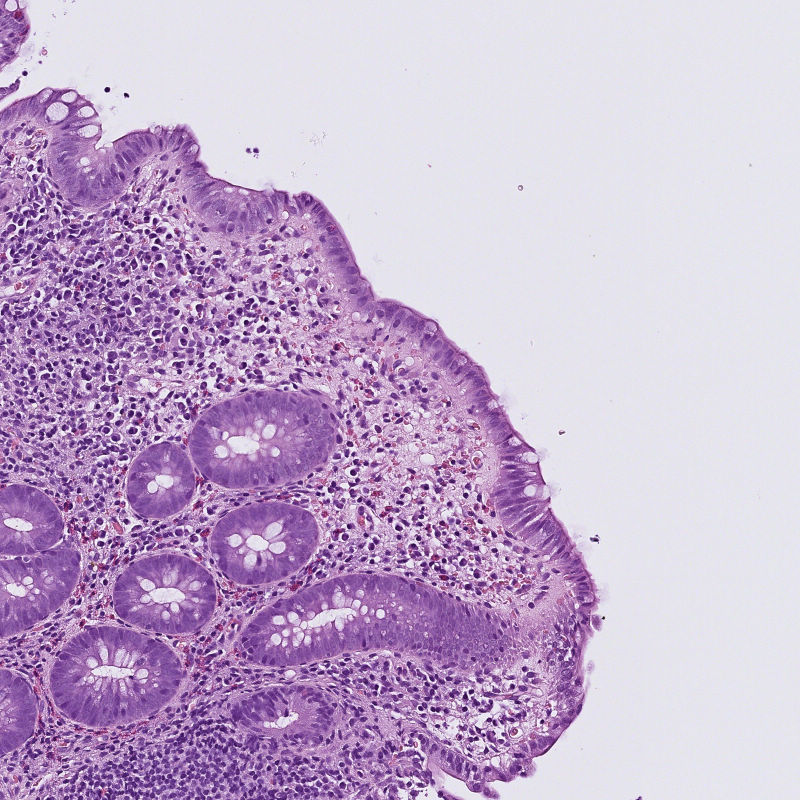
Colon biopsy, H&E, 10×.
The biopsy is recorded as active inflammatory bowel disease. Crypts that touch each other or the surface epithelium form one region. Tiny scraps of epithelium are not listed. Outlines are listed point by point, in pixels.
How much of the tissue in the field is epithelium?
About 35%.
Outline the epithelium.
(0, 111) (0, 130) (13, 123) (29, 122) (51, 135) (48, 162) (52, 175) (66, 197) (89, 209) (113, 200) (152, 156) (166, 154) (180, 168) (192, 209) (216, 234) (243, 239) (279, 224) (296, 226) (324, 258) (352, 323) (377, 334) (387, 332) (425, 367) (441, 372) (450, 390) (479, 423) (498, 466) (490, 497) (501, 522) (546, 560) (565, 588) (553, 617) (537, 626) (524, 626) (500, 613) (456, 602) (424, 583) (402, 576) (354, 573) (274, 603) (243, 631) (237, 650) (248, 662) (269, 668) (292, 667) (341, 653) (397, 651) (446, 668) (490, 673) (527, 659) (533, 646) (545, 650) (554, 633) (557, 646) (546, 655) (553, 668) (554, 712) (544, 726) (513, 747) (505, 761) (480, 764) (472, 755) (463, 756) (431, 732) (414, 734) (429, 764) (465, 783) (473, 793) (497, 799) (499, 796) (490, 784) (509, 783) (522, 775) (535, 758) (557, 742) (582, 710) (584, 674) (580, 647) (586, 644) (599, 620) (595, 615) (596, 586) (583, 556) (550, 507) (540, 463) (530, 459) (535, 449) (513, 427) (484, 371) (446, 336) (436, 321) (416, 320) (413, 309) (375, 293) (342, 228) (324, 204) (309, 193) (254, 190) (216, 178) (200, 158) (201, 147) (194, 135) (179, 125) (136, 130) (109, 147) (98, 147) (102, 137) (99, 115) (91, 101) (73, 89) (48, 87); excluding (355, 612) (354, 614) (348, 615) (341, 619) (342, 623) (341, 628) (339, 628) (337, 626) (336, 622) (334, 620) (329, 621) (325, 624) (317, 627) (307, 627) (306, 628) (302, 627) (303, 622) (310, 621) (317, 615) (323, 612) (339, 609) (351, 609)
(18, 0) (0, 0) (0, 73) (17, 57) (31, 30)
(21, 484) (0, 488) (0, 555) (14, 557) (0, 560) (0, 639) (28, 630) (63, 605) (81, 567) (76, 550) (57, 545) (65, 525) (53, 502)
(169, 442) (150, 447) (130, 470) (127, 498) (142, 516) (153, 519) (172, 516) (191, 502) (196, 491) (197, 479) (191, 463) (183, 451)
(330, 405) (271, 390) (220, 402) (192, 430) (192, 458) (205, 477) (231, 489) (266, 489) (301, 478) (326, 463) (335, 448) (338, 423); excluding (259, 437) (259, 447) (253, 453) (236, 453) (228, 443) (228, 440) (232, 437) (251, 437) (254, 434) (257, 434)
(313, 515) (277, 502) (244, 507) (218, 523) (211, 550) (223, 573) (239, 583) (278, 581) (298, 570) (317, 547) (321, 534)
(169, 646) (128, 629) (89, 626) (54, 661) (53, 699) (68, 717) (93, 728) (148, 715) (166, 705) (183, 680)
(117, 580) (113, 589) (117, 613) (142, 629) (191, 634) (212, 618) (217, 601) (213, 578) (191, 559) (175, 553) (148, 556)
(0, 669) (0, 757) (18, 748) (33, 733) (38, 715) (26, 680)
(230, 706) (232, 721) (255, 732) (295, 714) (295, 719) (278, 730) (286, 740) (298, 746) (319, 745) (339, 721) (332, 699) (309, 684) (266, 688) (238, 697)